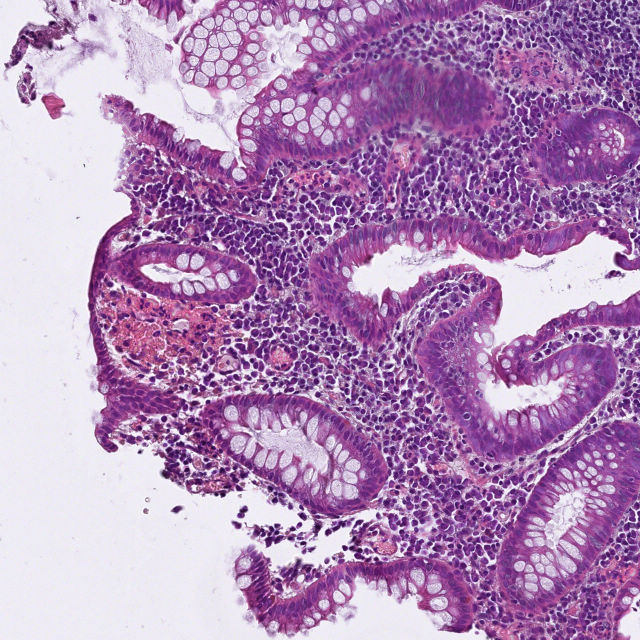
Colon biopsy, H&E, 10×.
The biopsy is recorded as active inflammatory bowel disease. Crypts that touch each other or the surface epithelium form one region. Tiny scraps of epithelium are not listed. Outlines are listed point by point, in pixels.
Epithelium:
99,108 138,141 235,188 258,183 277,158 346,155 399,121 476,133 490,119 488,86 466,72 431,74 392,60 336,80 325,77 360,44 404,24 451,21 482,5 519,13 546,0 221,0 192,24 180,45 182,76 213,93 248,87 263,72 263,28 296,27 304,20 309,30 297,47 302,66 280,74 242,112 236,125 238,155 187,138 121,96 106,94
110,0 126,5 131,4 135,0 152,17 165,23 169,23 173,19 180,21 185,16 190,15 193,12 191,6 199,0 188,0 192,5 190,7 184,0
639,126 610,109 565,116 551,136 535,140 538,168 558,186 615,180 639,158
121,187 115,187 114,190 129,198 131,213 114,223 101,239 88,290 89,329 96,356 97,390 105,402 95,423 95,436 99,445 110,453 118,448 110,438 110,433 124,420 135,415 152,416 170,412 175,406 175,400 169,392 130,377 112,356 96,314 96,297 103,278 116,277 163,301 183,305 233,304 249,296 255,285 254,276 246,265 203,247 147,243 112,253 112,238 126,230 138,216 135,197; excluding 141,268 145,265 163,263 168,268 173,268 179,273 201,275 204,279 191,280 184,278 176,282 154,281 147,276
311,263 318,303 359,340 372,346 384,341 398,321 434,287 466,270 463,265 450,265 426,272 406,290 399,292 388,288 380,297 353,290 355,269 368,264 376,253 382,254 392,245 405,244 422,254 436,251 445,258 460,246 481,259 499,263 514,259 522,251 537,257 554,255 578,245 594,232 624,247 614,255 619,266 639,270 639,256 628,258 630,241 626,232 609,218 587,218 574,224 519,232 507,238 498,237 481,224 463,217 407,218 389,225 355,229 317,254
639,290 616,304 571,309 534,335 495,345 491,327 501,313 502,288 479,277 472,302 428,334 420,364 477,454 497,462 531,454 579,424 611,391 618,371 610,351 574,345 541,361 531,356 578,327 638,326; excluding 484,385 487,379 502,381 510,387 513,385 534,387 558,381 561,391 557,398 548,404 533,404 523,409 495,412 485,397
203,413 203,425 226,455 313,513 337,517 364,509 386,482 385,462 369,438 306,397 231,395; excluding 264,431 275,433 296,429 308,442 316,443 327,457 326,468 318,469 313,463 304,462 295,453 288,454 283,450 265,446 262,442
639,426 615,422 589,436 535,486 498,561 512,608 550,606 581,583 639,490; excluding 580,491 584,495 583,513 576,515 575,523 558,539 556,547 552,549 552,542 547,538 547,534 553,529 549,522 554,518 555,505 561,495
234,562 235,580 251,612 270,635 292,637 318,626 350,603 357,577 374,590 397,593 404,599 414,596 420,609 446,618 442,625 446,632 466,631 473,618 463,579 436,560 345,563 294,596 283,596 274,589 265,557 255,547 243,548
639,561 617,594 613,606 614,623 611,639 630,639 629,635 619,631 620,620 630,611 632,600 639,593
Epithelium makes up about 40% of the tissue, in 10 regions, 7 cut by the border.